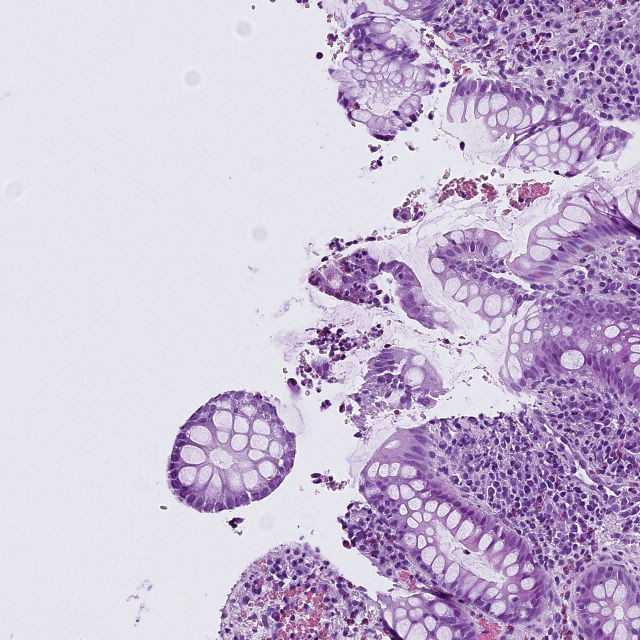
Colonic mucosa, H&E; the field is about 0.6 mm wide.
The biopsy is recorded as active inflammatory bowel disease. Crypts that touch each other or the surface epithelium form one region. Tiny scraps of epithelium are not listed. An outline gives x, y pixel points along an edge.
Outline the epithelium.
447,0 385,0 397,18 357,4 350,15 354,23 344,34 352,36 338,68 327,68 338,83 336,102 353,127 361,123 372,137 388,142 418,119 422,97 434,88 432,68 419,63 419,53 393,29 398,17 433,21
447,104 448,119 453,118 451,109 461,103 460,119 466,121 472,101 474,117 481,118 491,133 512,141 510,156 521,167 565,166 570,177 589,170 595,161 615,163 631,138 625,130 601,125 556,95 542,96 507,82 464,79 452,89
307,279 310,285 331,297 379,308 383,290 375,279 384,272 389,273 408,318 430,330 440,327 453,333 458,327 446,310 435,306 424,296 421,282 413,270 396,259 381,260 361,249 332,265 313,269
443,235 445,242 436,245 428,263 441,283 457,280 466,290 461,300 466,307 479,300 479,315 492,323 517,316 528,305 509,331 499,373 508,391 525,393 549,378 593,378 639,411 639,309 545,294 585,255 613,239 639,239 639,189 631,199 628,188 616,195 613,184 585,186 531,231 526,251 514,258 511,251 499,254 506,241 494,231 473,227
436,369 427,361 417,363 418,353 412,349 386,347 369,362 360,389 350,396 359,407 350,420 363,429 369,419 381,414 395,421 415,404 430,407 442,390
259,395 221,394 208,402 207,416 192,416 183,426 169,458 168,481 190,507 218,513 249,505 271,494 289,474 296,437
398,429 361,472 360,491 426,579 407,597 376,595 384,632 391,639 477,639 464,605 512,626 539,617 550,584 527,543 435,475 427,424; excluding 438,530 441,528 456,538 459,544 463,547 463,554 465,556 469,556 471,554 478,554 481,556 495,572 501,574 502,582 499,584 496,581 491,581 483,578 466,567 464,564 451,559 443,549
598,565 582,578 575,598 583,633 587,639 639,639 639,582 618,565
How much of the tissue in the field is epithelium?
About 45%.